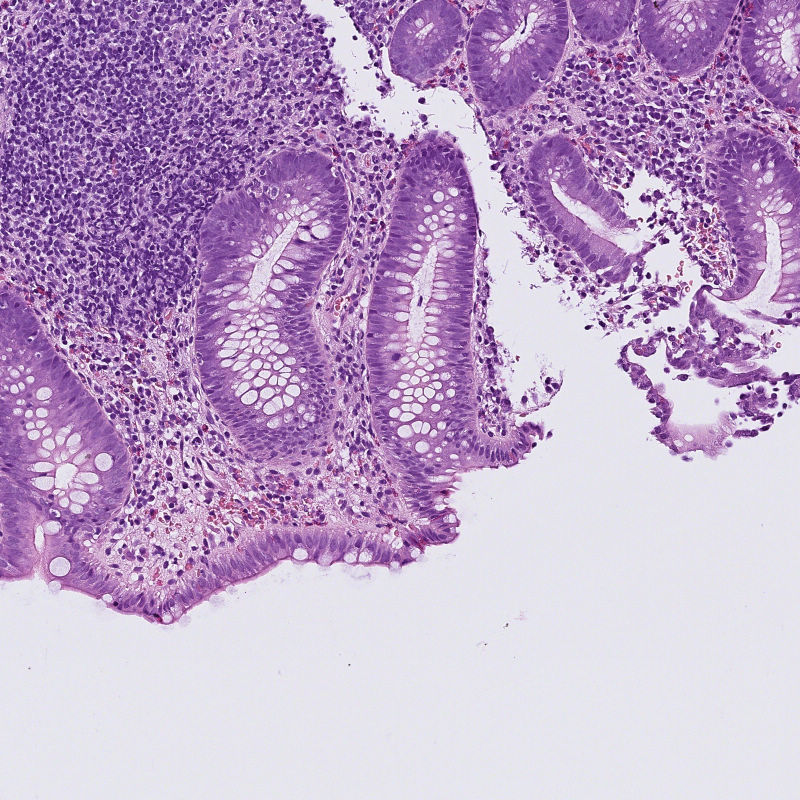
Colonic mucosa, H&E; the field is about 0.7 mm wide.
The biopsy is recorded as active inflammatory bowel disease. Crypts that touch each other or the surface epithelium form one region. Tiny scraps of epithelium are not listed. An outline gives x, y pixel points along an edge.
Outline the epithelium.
(445, 0) (421, 1) (398, 23) (389, 49) (391, 68) (398, 76) (411, 82) (424, 78) (457, 46) (464, 24) (459, 11)
(566, 0) (491, 0) (480, 13) (467, 60) (474, 92) (487, 109) (499, 114) (518, 109) (557, 68) (570, 33)
(581, 33) (599, 45) (618, 39) (638, 9) (645, 49) (663, 69) (688, 77) (713, 58) (739, 0) (570, 0)
(753, 0) (743, 25) (742, 63) (775, 107) (799, 115) (799, 0)
(461, 152) (433, 133) (413, 149) (367, 311) (372, 422) (412, 523) (392, 539) (330, 527) (266, 529) (205, 557) (172, 587) (124, 584) (95, 545) (128, 493) (128, 452) (31, 307) (3, 284) (0, 581) (28, 578) (44, 561) (47, 580) (168, 625) (285, 560) (400, 568) (416, 560) (415, 552) (451, 543) (460, 522) (449, 504) (457, 474) (512, 467) (543, 432) (526, 423) (495, 439) (478, 429) (472, 312) (480, 218); excluding (435, 246) (436, 260) (433, 266) (433, 280) (430, 287) (429, 297) (424, 309) (425, 330) (422, 339) (413, 346) (411, 344) (409, 328) (411, 316) (411, 302) (415, 295) (414, 286) (412, 282) (417, 279) (419, 273) (423, 268) (423, 264) (425, 262) (425, 259) (428, 257) (427, 256) (430, 248)
(299, 150) (272, 157) (254, 192) (222, 200) (200, 238) (202, 389) (246, 455) (275, 467) (327, 431) (338, 405) (314, 302) (348, 227) (349, 193) (328, 158); excluding (297, 221) (298, 225) (271, 268) (271, 276) (265, 289) (255, 300) (253, 300) (250, 294) (250, 282) (255, 267) (261, 263) (261, 259) (269, 251) (275, 240) (283, 233) (286, 227) (292, 221)
(540, 140) (528, 160) (526, 186) (544, 226) (591, 270) (618, 283) (635, 273) (636, 280) (641, 282) (646, 266) (644, 257) (654, 245) (648, 242) (639, 252) (629, 254) (574, 214) (557, 197) (553, 183) (570, 200) (592, 211) (609, 229) (623, 231) (636, 226) (614, 195) (590, 174) (566, 137) (553, 135)
(730, 128) (711, 155) (716, 201) (731, 231) (736, 256) (732, 282) (720, 298) (729, 303) (739, 301) (755, 290) (766, 269) (766, 219) (770, 218) (777, 225) (781, 248) (779, 283) (772, 297) (776, 303) (790, 307) (780, 318) (751, 308) (742, 314) (782, 328) (799, 327) (799, 171) (770, 133)
(710, 285) (696, 292) (689, 324) (679, 334) (668, 326) (646, 343) (640, 337) (630, 341) (617, 361) (631, 383) (646, 392) (659, 420) (652, 434) (673, 456) (701, 451) (712, 458) (732, 447) (729, 436) (754, 438) (768, 431) (774, 418) (764, 410) (775, 408) (778, 397) (761, 386) (752, 388) (754, 382) (776, 386) (781, 381) (789, 399) (799, 399) (799, 373) (772, 377) (748, 364) (759, 348) (740, 339) (744, 324) (719, 314) (707, 300); excluding (628, 349) (631, 348) (636, 355) (647, 358) (656, 353) (663, 341) (666, 361) (674, 369) (692, 368) (698, 378) (705, 378) (719, 388) (744, 386) (748, 390) (739, 395) (735, 403) (738, 410) (724, 411) (719, 416) (716, 426) (676, 427) (670, 420) (672, 409) (669, 401) (663, 396) (663, 386) (655, 385) (647, 375) (646, 369) (629, 359)
(682, 285) (669, 286) (655, 280) (641, 292) (641, 305) (646, 307) (646, 318) (650, 320) (658, 316) (661, 311) (667, 311) (671, 307) (679, 308) (685, 295)
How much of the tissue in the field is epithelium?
About 45%.